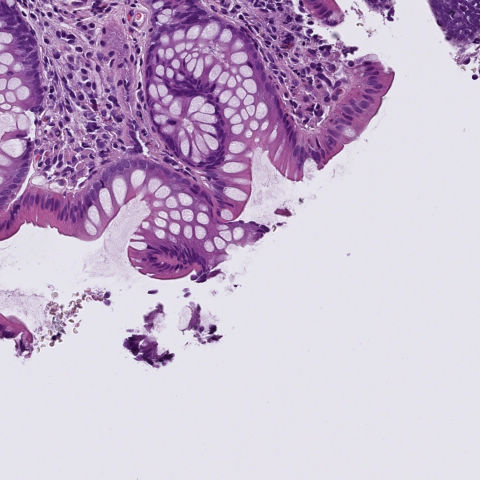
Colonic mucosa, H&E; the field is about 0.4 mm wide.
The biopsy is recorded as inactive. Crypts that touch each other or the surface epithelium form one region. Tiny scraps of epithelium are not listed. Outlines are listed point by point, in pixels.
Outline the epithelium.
0,242 24,224 91,241 139,201 147,214 127,249 131,264 160,280 195,273 191,278 202,282 219,272 229,249 255,246 266,232 242,218 257,153 296,182 309,165 321,170 378,114 393,76 370,53 351,60 343,99 319,128 306,131 289,114 244,28 214,14 204,0 140,0 148,12 143,92 151,128 174,156 203,173 206,184 144,157 124,157 75,192 31,185 20,194 33,159 32,118 44,108 40,48 19,0 0,0 0,114 13,119 0,137
301,0 315,18 327,27 336,27 344,21 344,14 335,0
428,0 435,19 448,40 457,45 464,45 475,39 479,33 479,0
0,313 0,337 13,340 20,349 26,348 32,339 26,326 17,319
125,343 126,346 138,358 145,360 151,364 154,364 156,362 163,363 172,357 172,355 167,352 158,355 156,353 156,344 154,342 148,341 144,346 141,346 139,344 139,341 145,339 145,337 142,335 134,335 130,337
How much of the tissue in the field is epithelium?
About 55%.